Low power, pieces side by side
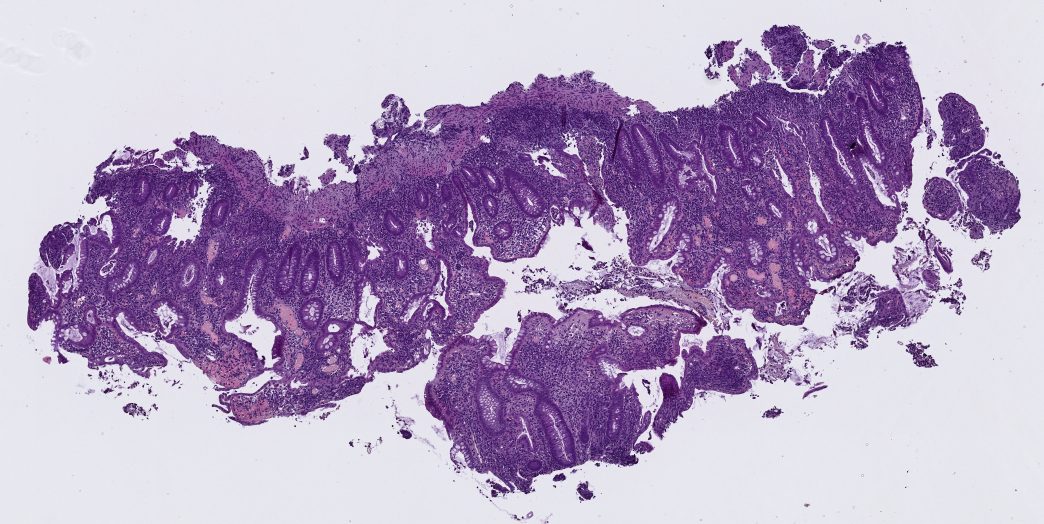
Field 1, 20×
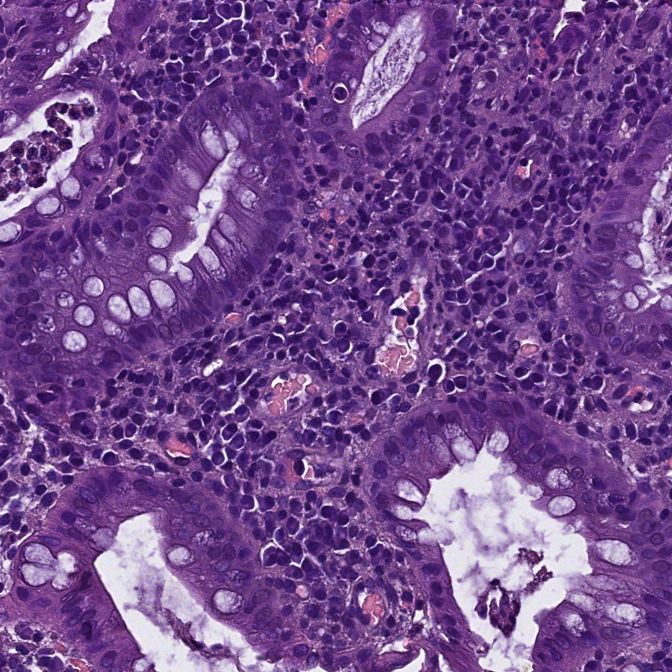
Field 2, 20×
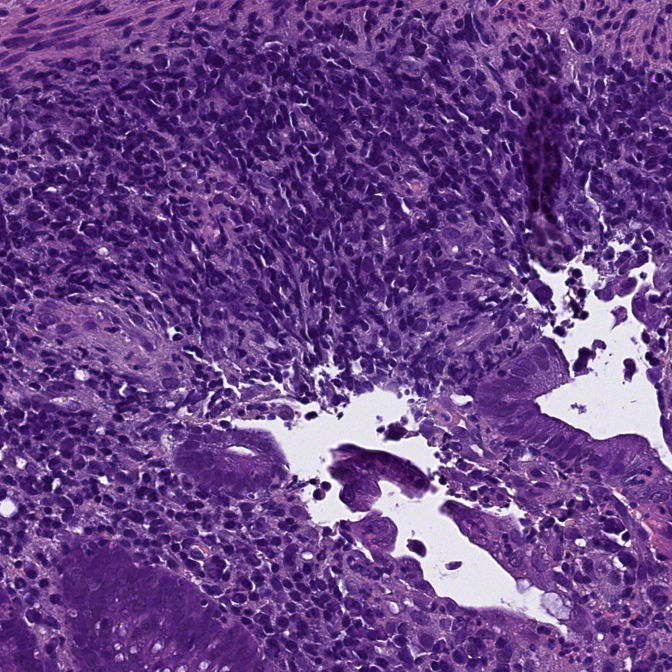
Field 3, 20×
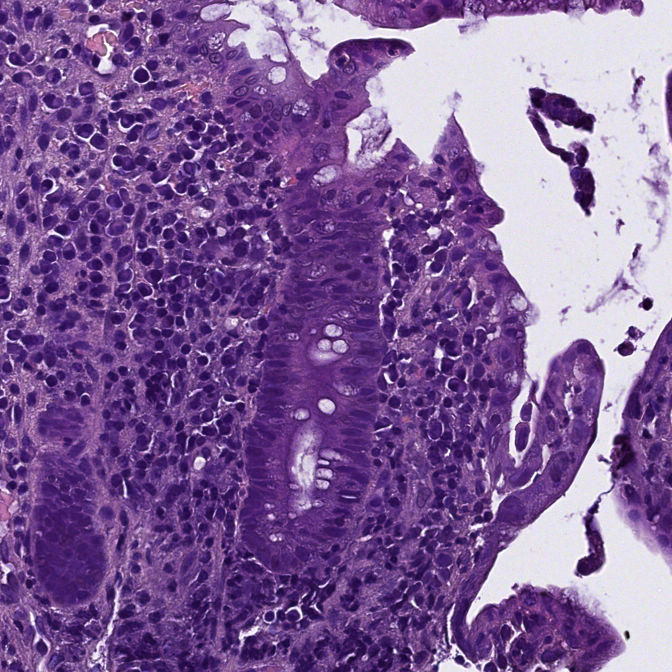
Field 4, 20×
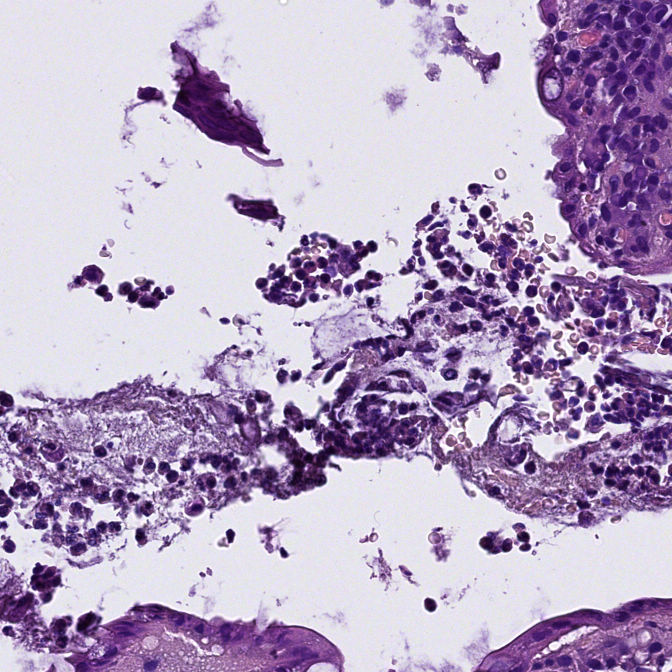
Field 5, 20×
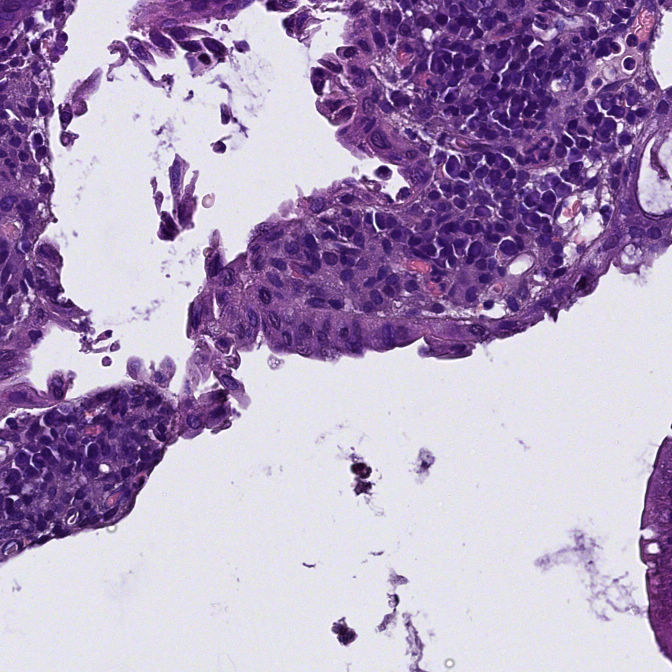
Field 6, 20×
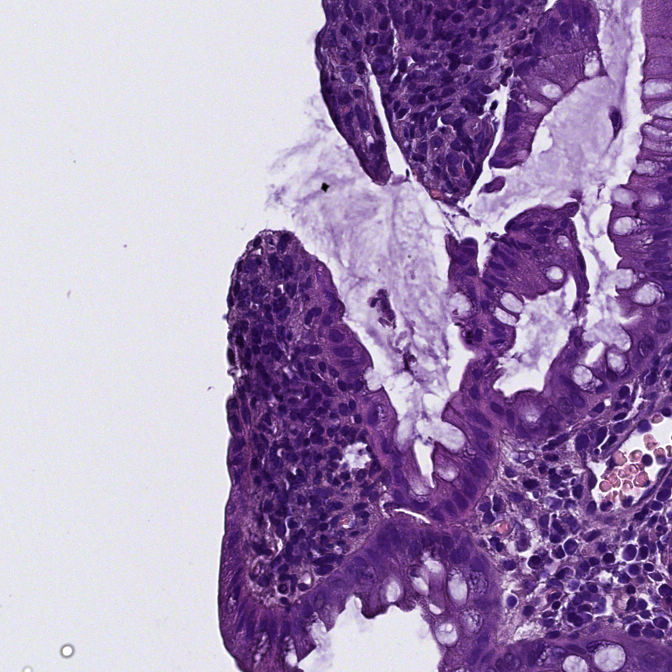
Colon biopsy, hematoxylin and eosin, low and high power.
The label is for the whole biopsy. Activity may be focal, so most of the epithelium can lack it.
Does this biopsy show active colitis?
Inflammatory bowel disease, active.